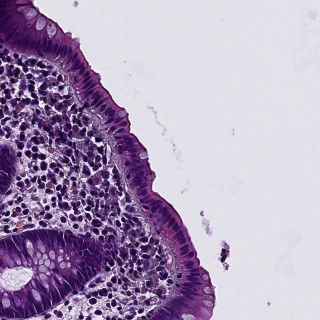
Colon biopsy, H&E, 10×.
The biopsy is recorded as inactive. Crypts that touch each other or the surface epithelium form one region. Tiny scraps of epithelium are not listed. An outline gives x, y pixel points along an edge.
Epithelium:
0,0 0,39 13,50 51,61 64,73 106,134 142,215 173,259 175,278 168,299 139,319 211,319 216,295 180,216 153,189 156,174 127,113 104,87 79,43 33,0
111,253 89,236 59,229 0,239 0,317 32,318 58,306 107,271
7,145 0,145 0,202 13,183 18,170 16,154
Epithelium makes up about 45% of the tissue, in 3 regions, 3 cut by the border.